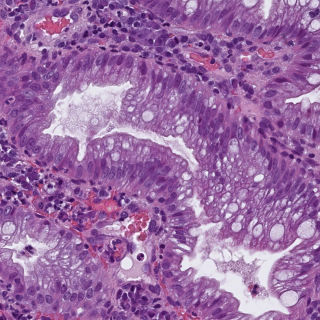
Colon biopsy, H&E, 10×.
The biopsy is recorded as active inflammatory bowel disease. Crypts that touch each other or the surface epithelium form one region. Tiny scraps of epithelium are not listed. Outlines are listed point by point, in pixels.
Epithelium:
0,57 0,108 22,149 161,210 158,279 200,319 304,311 319,286 319,183 261,131 319,146 319,102 304,102 319,89 319,0 272,0 267,13 265,0 135,0 183,28 288,45 287,69 248,101 130,54; excluding 183,260 185,257 194,259 199,251 208,257 215,246 221,246 226,250 244,249 250,252 281,253 282,255 270,271 268,286 277,299 281,300 286,295 294,295 295,300 285,307 285,312 271,310 257,316 245,313 239,309 240,301 223,289 216,280 204,275 198,276 198,272 192,266 183,269; excluding 45,130 54,120 54,109 59,100 74,93 81,93 89,86 120,86 128,83 129,86 121,95 117,122 143,133 155,133 168,139 179,139 191,151 195,163 192,164 168,146 126,132 116,131 99,138 88,136 82,141 72,136 53,135
0,203 0,276 14,293 63,319 98,319 111,280 97,249 44,214
Epithelium makes up about 60% of the tissue, in 2 regions, 2 cut by the border.